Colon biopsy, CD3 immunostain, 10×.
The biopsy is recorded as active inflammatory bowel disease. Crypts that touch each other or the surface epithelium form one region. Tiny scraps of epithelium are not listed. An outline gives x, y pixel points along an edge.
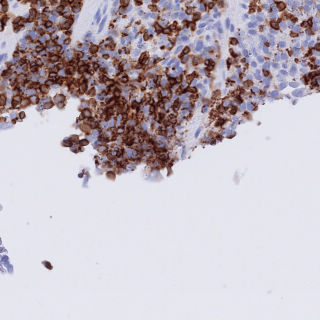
There is no epithelium in this field.